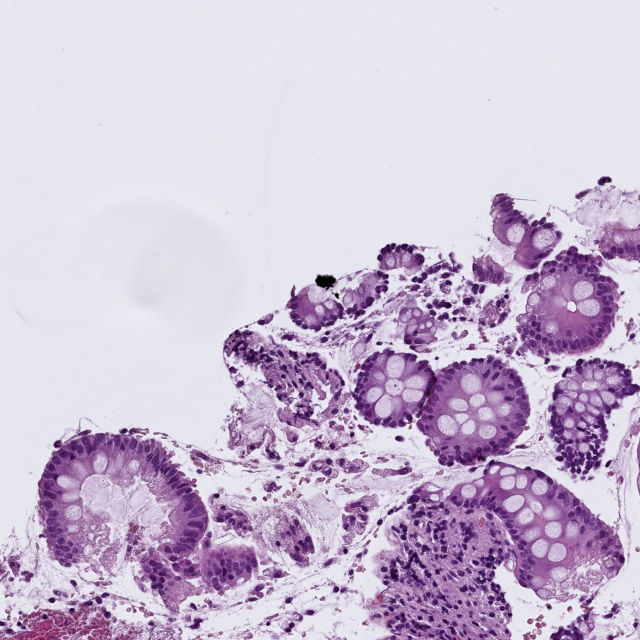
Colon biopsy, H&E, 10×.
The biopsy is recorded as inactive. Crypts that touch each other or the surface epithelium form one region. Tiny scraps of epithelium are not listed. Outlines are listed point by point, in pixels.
Epithelium makes up about 45% of the tissue, in 12 regions, 3 cut by the border.
Epithelium:
425,260 415,245 387,245 378,255 378,267 365,273 355,288 344,288 324,299 314,299 309,287 292,292 290,317 299,327 316,332 345,317 363,315 388,292 390,271 402,268 415,273
473,261 472,272 479,280 498,285 511,282 513,277 506,270 506,266 500,264 491,256 484,255
498,194 492,202 493,230 512,250 512,263 529,272 522,283 525,311 517,318 523,346 540,357 577,356 597,348 610,334 619,306 616,283 601,269 614,259 639,262 639,225 610,222 595,241 598,255 574,247 548,261 562,234 543,219 529,218 511,197
224,342 228,355 234,352 247,364 260,366 262,382 285,404 277,413 288,425 308,425 316,431 323,420 341,412 352,394 360,414 376,426 396,429 414,424 439,463 448,467 499,455 517,440 530,415 520,376 492,355 435,370 415,354 387,348 363,364 351,394 342,391 345,381 317,352 303,355 240,329
411,299 404,302 400,308 397,318 398,325 402,330 404,342 416,352 425,354 429,352 430,346 437,338 438,322 434,316
621,363 584,361 568,367 555,385 549,406 550,435 573,468 593,466 608,438 607,421 612,412 638,391 630,369
38,485 39,517 48,553 64,568 87,563 109,539 105,518 82,497 85,482 102,476 116,482 140,479 167,507 169,522 158,544 140,558 138,584 175,605 203,592 222,596 258,573 253,548 214,548 207,531 212,520 226,532 246,539 255,530 248,517 233,510 219,491 209,496 205,506 194,482 172,460 172,452 156,440 86,434 57,451
308,469 312,472 318,471 328,478 335,478 340,471 346,474 354,473 358,478 369,465 357,458 351,462 343,457 337,459 327,457 312,461
375,494 366,494 357,500 345,503 341,515 341,526 345,533 341,537 343,543 338,549 338,554 347,554 355,535 364,532 369,519 368,512 379,505
411,497 434,511 455,507 495,514 514,544 517,581 544,600 580,566 597,566 600,576 611,577 625,563 612,528 539,469 492,460 472,480 452,489 425,482
281,516 273,527 274,545 280,553 286,554 297,563 302,563 307,554 313,550 313,541 297,518
591,620 586,616 578,616 568,625 560,627 549,639 587,639 592,630